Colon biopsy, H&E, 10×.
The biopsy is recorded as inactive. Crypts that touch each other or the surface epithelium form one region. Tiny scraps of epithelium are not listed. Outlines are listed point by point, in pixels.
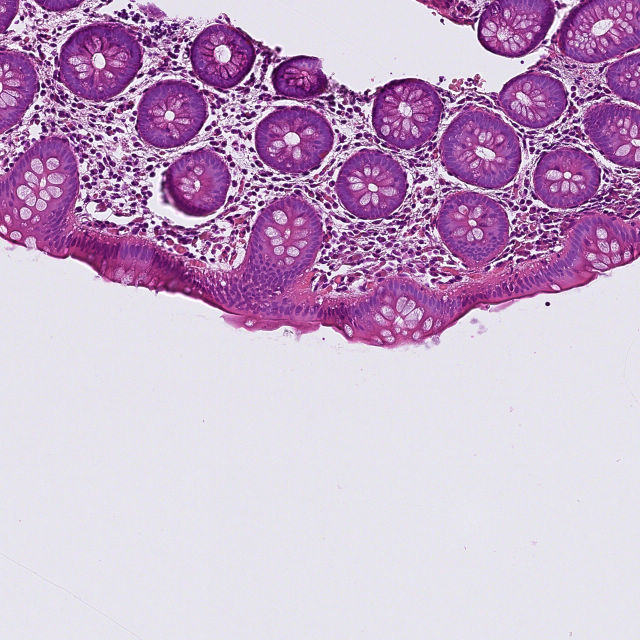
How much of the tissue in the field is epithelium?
About 55%.
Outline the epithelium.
(20, 51) (0, 52) (0, 135) (25, 115) (40, 86) (33, 63)
(19, 0) (0, 0) (0, 34) (8, 29) (19, 9)
(33, 0) (44, 9) (54, 13) (69, 11) (86, 0)
(95, 23) (79, 29) (61, 48) (58, 67) (63, 83) (71, 92) (89, 101) (104, 102) (124, 91) (134, 80) (143, 63) (143, 52) (125, 28)
(186, 81) (160, 81) (141, 99) (136, 128) (141, 138) (153, 147) (167, 149) (187, 144) (205, 123) (207, 103) (195, 86)
(220, 23) (201, 32) (191, 44) (189, 58) (194, 73) (202, 82) (225, 90) (239, 84) (251, 72) (257, 52) (242, 30)
(258, 125) (255, 147) (260, 158) (284, 174) (296, 175) (316, 169) (334, 143) (333, 131) (327, 120) (309, 108) (280, 107)
(286, 59) (272, 74) (273, 87) (279, 94) (306, 100) (322, 94) (329, 87) (330, 81) (318, 58) (299, 55)
(417, 78) (393, 79) (375, 95) (371, 113) (378, 136) (403, 150) (425, 143) (438, 129) (444, 111) (435, 88)
(463, 112) (441, 138) (442, 164) (454, 177) (483, 189) (509, 183) (523, 158) (516, 133) (501, 118) (482, 109)
(485, 7) (478, 21) (477, 37) (486, 50) (509, 59) (521, 58) (534, 51) (546, 37) (556, 15) (549, 0) (495, 0)
(529, 72) (509, 79) (500, 90) (497, 101) (515, 122) (538, 130) (554, 123) (562, 115) (568, 103) (568, 95) (559, 80) (548, 74)
(583, 1) (558, 31) (560, 50) (587, 65) (614, 59) (606, 73) (607, 85) (616, 95) (639, 105) (639, 52) (621, 57) (639, 47) (639, 0)
(592, 108) (584, 118) (585, 131) (591, 141) (613, 163) (639, 169) (639, 111) (620, 104) (601, 104)
(0, 174) (0, 236) (81, 261) (111, 282) (201, 300) (220, 309) (234, 326) (250, 331) (285, 326) (307, 333) (329, 327) (354, 343) (417, 345) (474, 309) (577, 288) (591, 281) (592, 271) (610, 271) (639, 258) (639, 220) (621, 222) (594, 214) (574, 225) (558, 252) (516, 272) (447, 291) (391, 277) (365, 294) (330, 298) (315, 293) (308, 282) (325, 233) (319, 213) (303, 199) (284, 197) (260, 213) (238, 267) (201, 271) (145, 239) (80, 227) (73, 217) (79, 166) (63, 138) (37, 141) (9, 172)
(205, 148) (184, 154) (165, 173) (165, 187) (173, 203) (193, 217) (205, 217) (217, 211) (225, 202) (232, 181) (226, 163)
(363, 150) (343, 165) (336, 192) (344, 207) (358, 218) (383, 219) (403, 203) (408, 178) (393, 158) (377, 150)
(451, 195) (437, 215) (437, 229) (442, 241) (468, 265) (488, 264) (505, 248) (510, 237) (510, 223) (505, 210) (484, 194) (459, 192)
(576, 147) (544, 154) (533, 174) (536, 193) (553, 208) (569, 209) (585, 203) (600, 185) (598, 165) (589, 154)